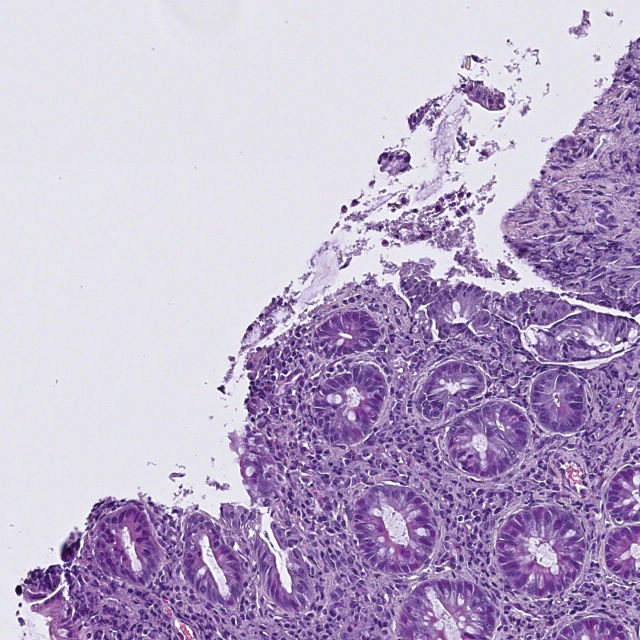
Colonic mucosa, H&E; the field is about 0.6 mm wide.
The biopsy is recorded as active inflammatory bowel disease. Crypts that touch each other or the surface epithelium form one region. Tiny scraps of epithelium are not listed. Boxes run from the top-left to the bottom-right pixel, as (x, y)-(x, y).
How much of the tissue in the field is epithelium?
About 30%.
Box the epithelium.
(460, 80)-(505, 110)
(377, 150)-(411, 175)
(312, 363)-(388, 445)
(314, 310)-(381, 359)
(400, 264)-(639, 364)
(416, 360)-(485, 421)
(531, 369)-(587, 434)
(94, 505)-(162, 586)
(182, 504)-(314, 612)
(240, 431)-(274, 505)
(351, 485)-(437, 575)
(446, 401)-(531, 479)
(495, 505)-(588, 598)
(603, 466)-(639, 581)
(31, 589)-(83, 639)
(397, 578)-(497, 639)
(557, 617)-(631, 639)